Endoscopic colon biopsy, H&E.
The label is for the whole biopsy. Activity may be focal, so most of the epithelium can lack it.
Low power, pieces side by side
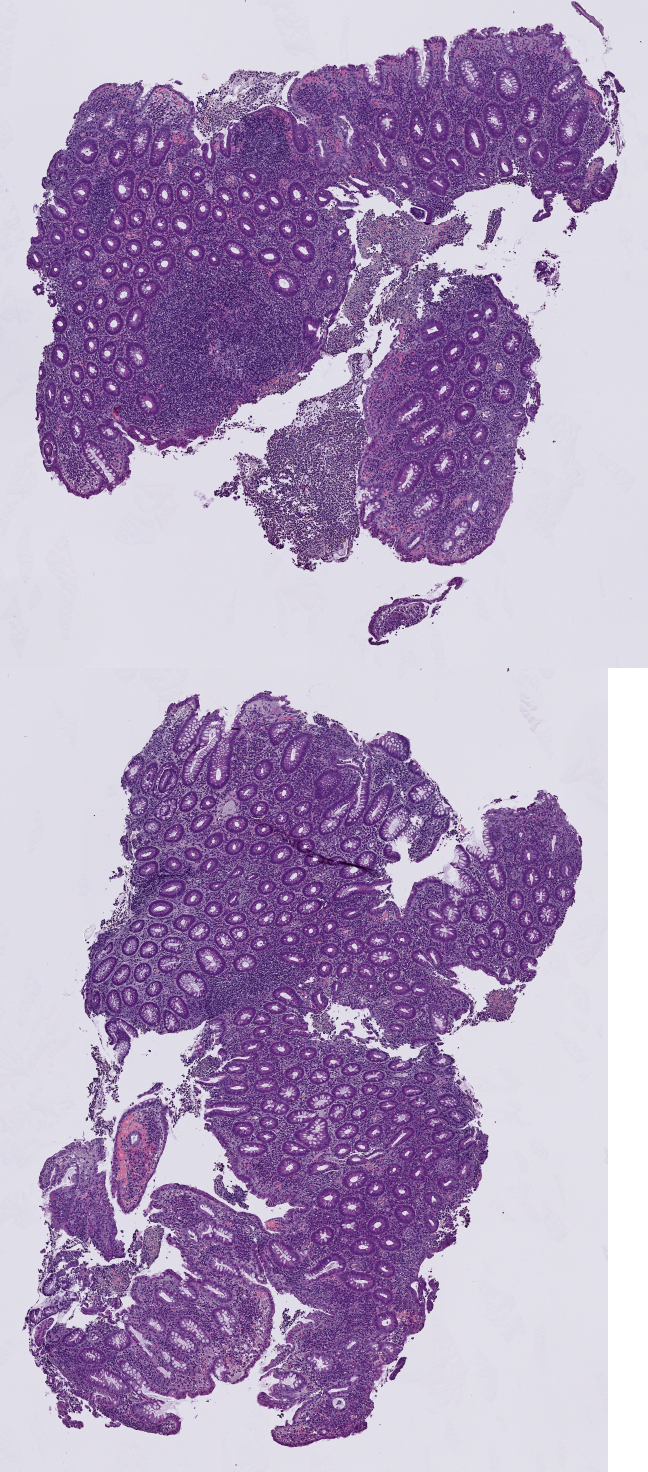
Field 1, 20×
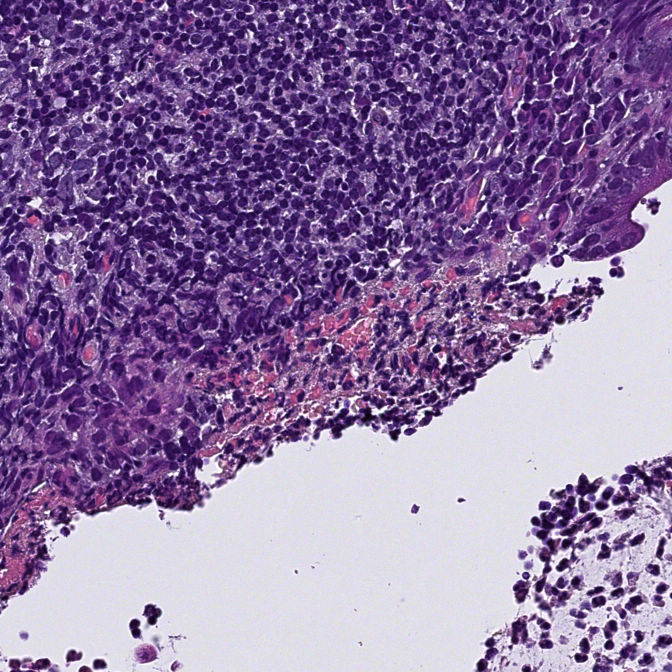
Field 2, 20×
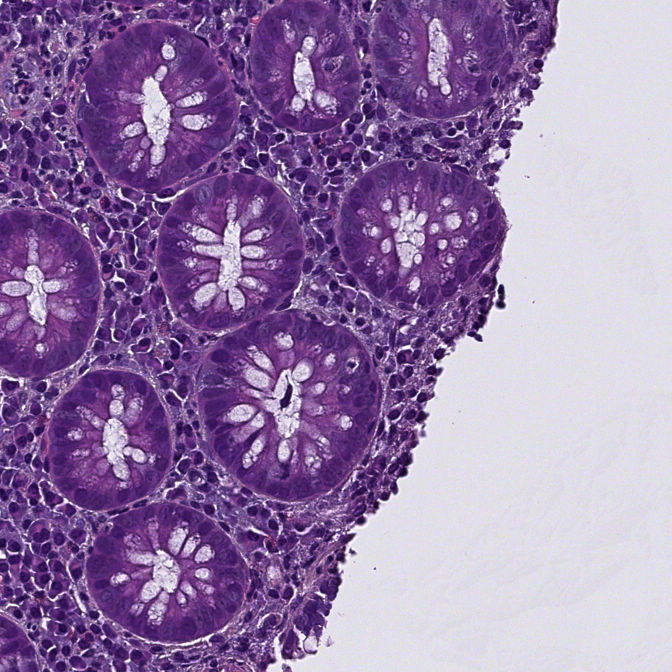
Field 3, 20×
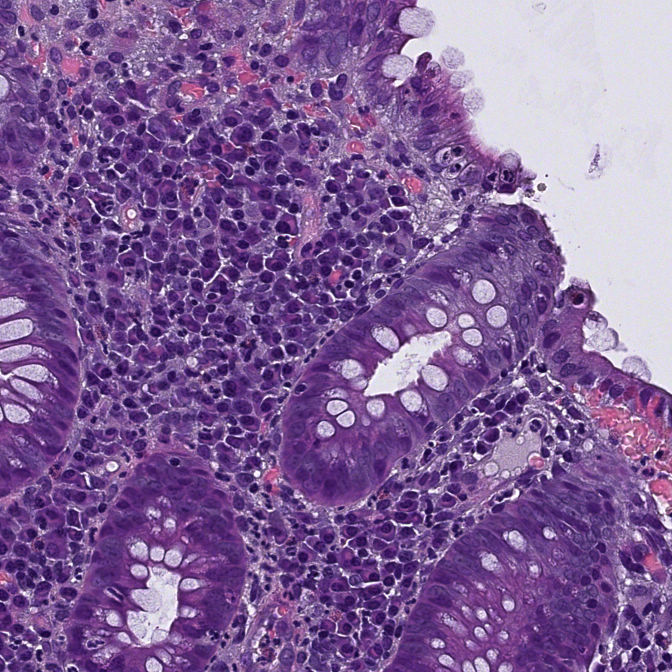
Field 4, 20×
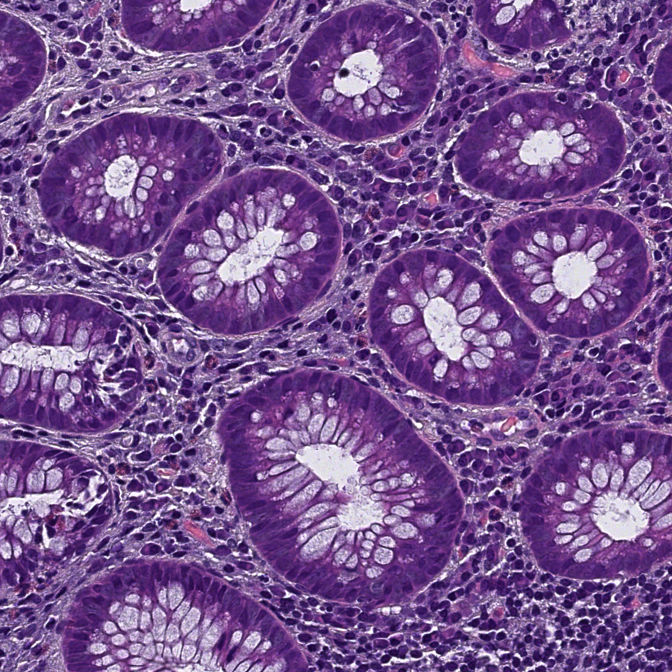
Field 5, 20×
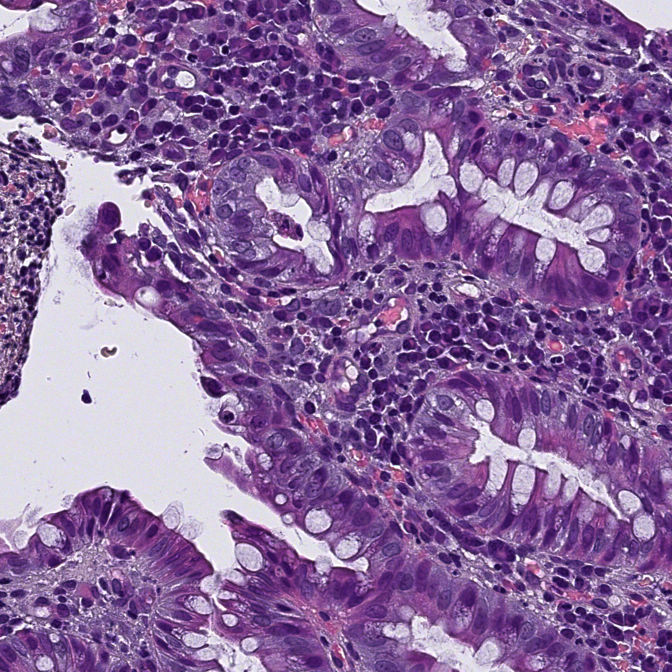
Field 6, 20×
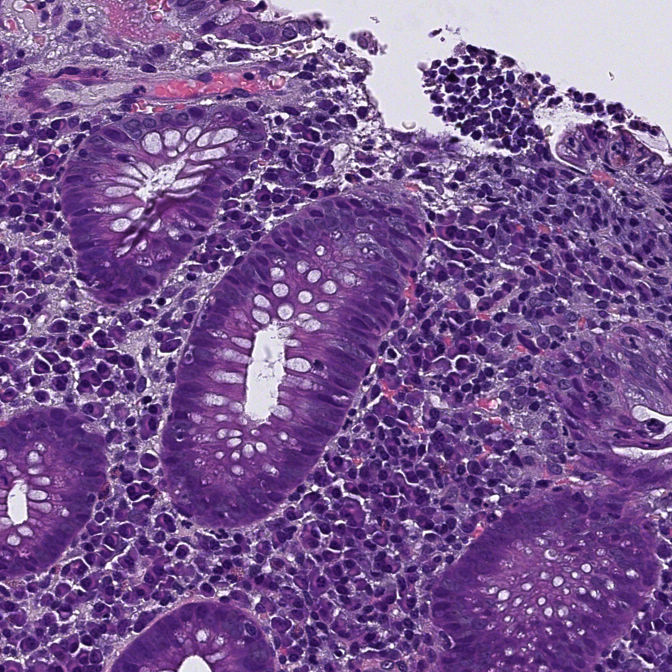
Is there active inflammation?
Inflammatory bowel disease, active.